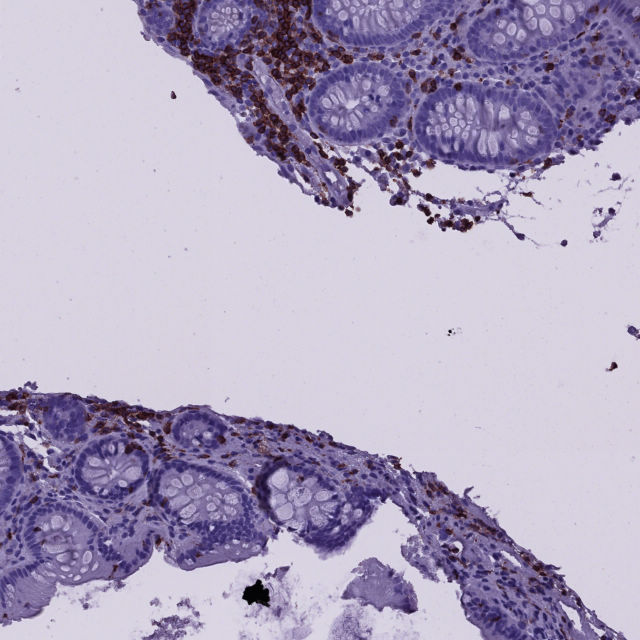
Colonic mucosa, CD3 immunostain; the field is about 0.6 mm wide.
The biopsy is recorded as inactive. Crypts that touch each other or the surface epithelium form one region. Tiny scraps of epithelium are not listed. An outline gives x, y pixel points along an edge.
Epithelium makes up about 40% of the tissue, in 15 regions, 7 cut by the border.
Epithelium:
(153, 0) (144, 11) (144, 20) (152, 29) (163, 31) (172, 25) (176, 18) (176, 12) (168, 1)
(197, 32) (201, 43) (208, 48) (227, 51) (264, 30) (270, 23) (270, 13) (261, 0) (204, 0) (198, 13)
(383, 64) (346, 64) (319, 81) (308, 109) (313, 124) (333, 143) (360, 144) (397, 124) (407, 109) (408, 98) (400, 78)
(312, 12) (331, 41) (368, 47) (404, 41) (468, 0) (313, 0)
(415, 117) (416, 138) (430, 154) (445, 161) (510, 168) (548, 152) (557, 133) (553, 115) (537, 99) (474, 83) (433, 92)
(466, 34) (477, 57) (520, 60) (554, 48) (606, 17) (639, 50) (639, 0) (509, 0) (477, 18)
(157, 529) (145, 526) (130, 539) (114, 539) (69, 504) (37, 508) (23, 533) (28, 560) (0, 575) (0, 624) (38, 616) (61, 587) (133, 575) (149, 560)
(0, 432) (0, 515) (9, 505) (22, 476) (17, 448)
(48, 396) (40, 405) (41, 421) (44, 428) (59, 443) (68, 444) (76, 441) (87, 427) (85, 408) (72, 395) (53, 394)
(108, 436) (83, 450) (76, 462) (74, 475) (82, 491) (92, 498) (116, 502) (144, 483) (150, 470) (150, 459) (145, 449) (136, 442)
(156, 472) (150, 495) (192, 532) (192, 538) (174, 553) (180, 569) (243, 562) (266, 551) (269, 532) (255, 520) (249, 497) (234, 476) (183, 460) (168, 462)
(171, 430) (174, 442) (184, 449) (216, 452) (227, 442) (228, 423) (215, 410) (195, 408) (183, 414)
(269, 463) (256, 483) (262, 512) (318, 551) (343, 550) (372, 517) (371, 488) (340, 487) (315, 468) (284, 457)
(343, 593) (344, 599) (354, 598) (361, 605) (380, 611) (391, 608) (410, 613) (416, 609) (415, 586) (410, 579) (373, 557) (358, 565) (355, 578)
(462, 589) (463, 611) (484, 639) (532, 639) (491, 601) (478, 583) (473, 581)